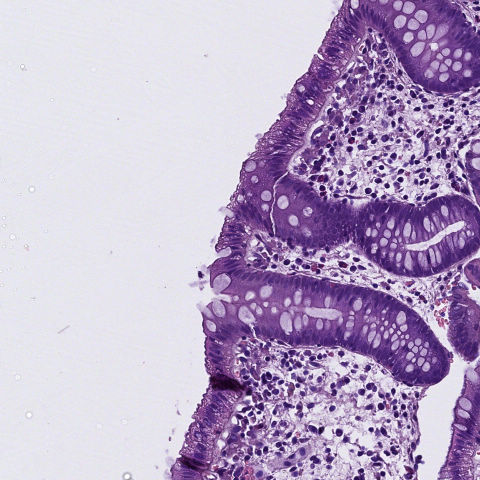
Colonic mucosa, H&E; the field is about 0.4 mm wide.
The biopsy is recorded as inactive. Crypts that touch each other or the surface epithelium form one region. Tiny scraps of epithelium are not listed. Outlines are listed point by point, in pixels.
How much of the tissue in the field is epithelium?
About 50%.
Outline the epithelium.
(450, 0) (345, 0) (280, 118) (242, 165) (209, 269) (219, 297) (202, 312) (209, 389) (170, 479) (206, 479) (246, 389) (236, 376) (241, 339) (345, 348) (412, 387) (435, 385) (448, 374) (448, 351) (411, 308) (367, 287) (258, 270) (249, 262) (249, 248) (259, 234) (314, 250) (348, 246) (391, 274) (412, 279) (469, 259) (466, 279) (479, 288) (479, 207) (451, 194) (424, 205) (377, 200) (354, 206) (322, 198) (291, 172) (292, 158) (369, 30) (383, 36) (409, 77) (428, 91) (449, 95) (479, 84) (479, 31)
(479, 138) (471, 143) (465, 155) (465, 169) (479, 204)
(462, 283) (449, 297) (448, 339) (461, 357) (476, 364) (455, 403) (450, 445) (437, 479) (475, 479) (479, 450) (479, 304)